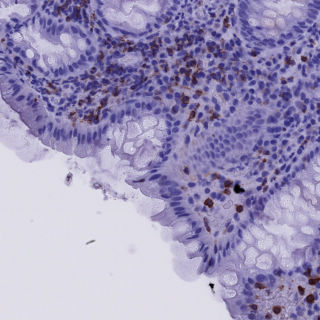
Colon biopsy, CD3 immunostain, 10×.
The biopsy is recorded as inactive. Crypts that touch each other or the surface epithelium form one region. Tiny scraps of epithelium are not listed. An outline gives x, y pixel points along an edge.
Epithelium makes up about 50% of the tissue, in 3 regions, 3 cut by the border.
Epithelium:
0,0 0,100 12,127 68,156 109,156 117,176 142,194 149,217 165,229 181,273 213,280 233,319 278,319 270,301 319,252 319,144 287,175 247,198 234,230 215,238 189,203 185,182 251,150 269,113 253,109 201,133 180,154 181,122 159,100 134,100 94,127 56,119 15,75 10,56 45,76 64,77 92,59 92,39 58,22 37,0
94,1 97,13 111,30 129,37 141,37 168,23 184,0
237,13 241,34 247,41 273,47 309,29 319,15 319,0 241,0